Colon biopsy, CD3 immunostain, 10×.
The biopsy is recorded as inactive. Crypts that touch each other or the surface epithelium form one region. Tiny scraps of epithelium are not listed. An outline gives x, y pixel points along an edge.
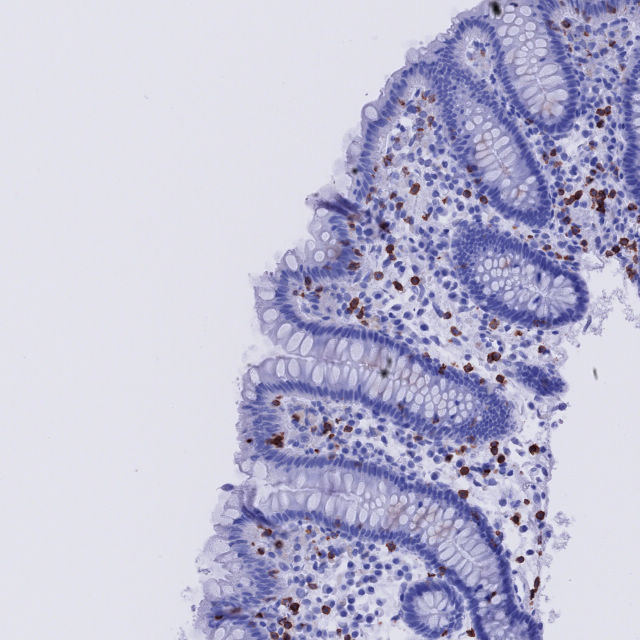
Epithelium makes up about 55% of the tissue, in 4 regions, 3 cut by the border.
Epithelium:
(639, 0) (485, 1) (457, 15) (426, 45) (408, 50) (404, 65) (362, 108) (359, 132) (344, 157) (347, 181) (312, 202) (310, 238) (254, 287) (259, 327) (283, 353) (251, 365) (241, 381) (235, 463) (244, 480) (226, 487) (206, 546) (213, 576) (203, 585) (196, 622) (206, 639) (270, 639) (254, 617) (282, 597) (286, 584) (258, 537) (293, 522) (416, 555) (464, 594) (478, 639) (543, 639) (542, 627) (517, 600) (504, 549) (478, 508) (448, 487) (411, 481) (383, 465) (289, 450) (280, 400) (360, 404) (425, 437) (472, 446) (514, 431) (514, 404) (484, 378) (374, 330) (311, 321) (297, 297) (363, 267) (365, 250) (353, 225) (377, 191) (382, 148) (413, 95) (435, 108) (454, 157) (478, 191) (506, 218) (544, 226) (552, 203) (542, 167) (515, 120) (468, 64) (466, 50) (483, 42) (522, 117) (541, 131) (562, 133) (578, 114) (580, 92) (561, 19) (626, 15) (639, 25)
(639, 39) (622, 89) (622, 169) (629, 193) (639, 202)
(457, 235) (458, 277) (484, 309) (512, 324) (545, 329) (578, 322) (587, 312) (585, 282) (529, 244) (475, 225)
(412, 586) (402, 599) (401, 608) (406, 624) (419, 639) (450, 639) (463, 627) (465, 605) (448, 584) (426, 581)